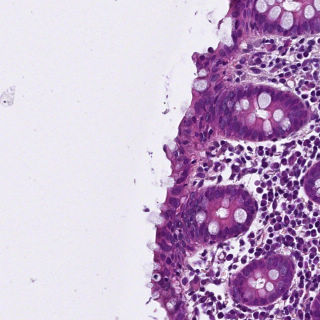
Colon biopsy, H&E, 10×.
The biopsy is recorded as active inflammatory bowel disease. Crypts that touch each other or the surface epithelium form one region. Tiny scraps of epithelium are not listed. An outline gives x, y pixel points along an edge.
Epithelium makes up about 50% of the tissue, in 3 regions, 2 cut by the border.
Epithelium:
319,0 230,0 230,40 192,57 196,71 191,104 174,145 166,150 171,184 153,250 151,292 167,319 190,319 177,287 188,259 201,247 245,233 258,210 253,196 238,185 191,191 194,156 216,137 254,143 283,139 309,118 304,104 288,91 251,83 229,85 226,67 251,36 318,34
293,262 280,254 251,262 234,277 229,286 232,297 251,307 273,303 284,296 292,284 296,272
319,162 307,173 304,182 304,189 310,199 319,204